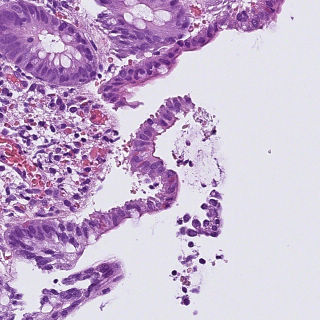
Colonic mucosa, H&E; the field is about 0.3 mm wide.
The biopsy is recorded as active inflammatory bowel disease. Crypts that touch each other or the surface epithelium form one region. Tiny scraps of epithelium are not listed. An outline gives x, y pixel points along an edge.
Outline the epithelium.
(0, 9) (2, 58) (54, 86) (83, 85) (95, 77) (97, 59) (78, 28) (29, 2)
(189, 97) (169, 98) (140, 127) (130, 143) (130, 165) (133, 171) (145, 177) (151, 187) (157, 190) (153, 196) (132, 200) (107, 211) (96, 210) (79, 223) (74, 220) (32, 219) (16, 224) (8, 232) (6, 240) (14, 256) (32, 263) (43, 273) (56, 270) (70, 272) (62, 280) (68, 287) (66, 290) (45, 288) (39, 299) (39, 309) (24, 313) (20, 319) (65, 319) (82, 305) (108, 294) (124, 278) (119, 261) (104, 261) (77, 272) (72, 270) (93, 241) (118, 228) (127, 219) (166, 210) (177, 200) (179, 180) (175, 172) (155, 154) (156, 140) (180, 119) (180, 113) (186, 115) (193, 104)
(104, 100) (117, 110) (136, 108) (138, 103) (131, 99) (136, 90) (170, 74) (183, 52) (205, 46) (222, 30) (249, 33) (277, 17) (285, 0) (258, 0) (218, 17) (191, 37) (187, 36) (191, 19) (179, 0) (95, 0) (103, 8) (99, 21) (110, 42) (108, 52) (127, 61) (101, 89)
(0, 275) (0, 319) (14, 319) (15, 311) (25, 304) (23, 294) (6, 284)
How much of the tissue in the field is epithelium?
About 45%.